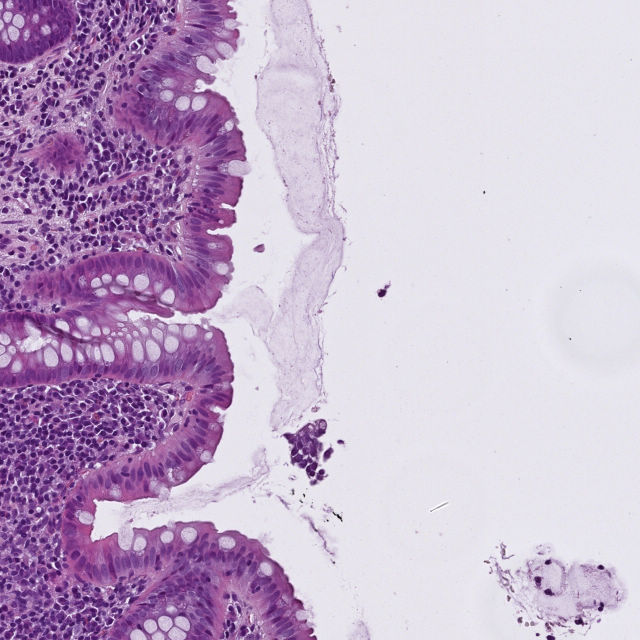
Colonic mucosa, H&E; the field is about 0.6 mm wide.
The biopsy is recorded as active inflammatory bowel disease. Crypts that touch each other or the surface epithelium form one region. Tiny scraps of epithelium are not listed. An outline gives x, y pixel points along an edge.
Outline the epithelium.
(185, 0) (177, 34) (141, 65) (115, 113) (120, 124) (154, 142) (194, 154) (182, 216) (184, 258) (123, 251) (36, 276) (27, 284) (32, 297) (76, 306) (55, 314) (0, 314) (0, 387) (114, 377) (144, 385) (185, 381) (197, 389) (179, 432) (142, 457) (92, 473) (65, 506) (64, 550) (76, 573) (99, 584) (128, 574) (157, 576) (107, 639) (216, 639) (229, 588) (253, 605) (268, 639) (317, 639) (283, 568) (258, 541) (237, 531) (176, 521) (135, 527) (128, 538) (92, 538) (98, 502) (159, 497) (209, 464) (234, 397) (235, 367) (223, 333) (205, 322) (165, 321) (176, 312) (213, 308) (231, 281) (233, 243) (216, 230) (237, 222) (244, 181) (233, 167) (247, 158) (237, 116) (201, 66) (237, 49) (237, 16) (230, 0)
(0, 63) (21, 65) (65, 43) (76, 23) (70, 5) (64, 0) (0, 0)
(65, 133) (51, 140) (40, 151) (41, 162) (58, 173) (68, 173) (80, 168) (85, 159) (79, 142) (73, 136)
(324, 419) (308, 423) (297, 432) (284, 435) (290, 446) (290, 463) (302, 469) (313, 486) (323, 481) (327, 476) (319, 462) (324, 448) (320, 438) (326, 433) (328, 427)
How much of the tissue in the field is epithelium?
About 40%.